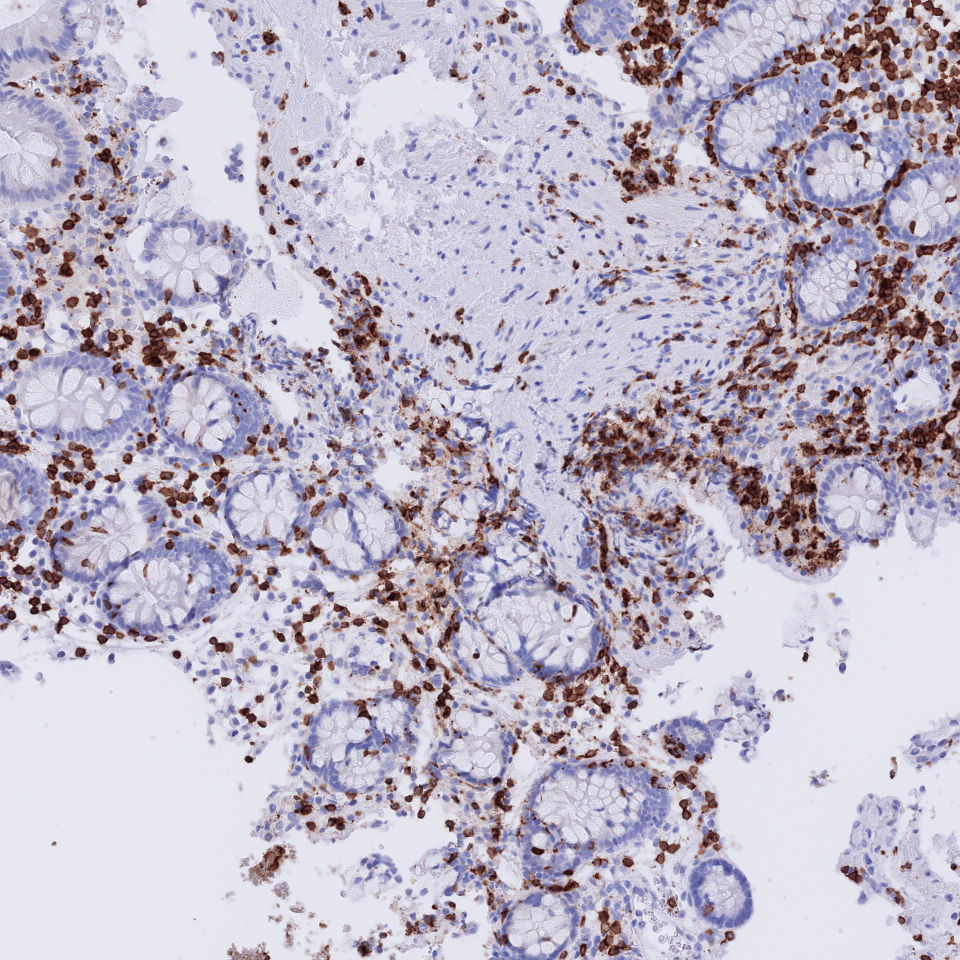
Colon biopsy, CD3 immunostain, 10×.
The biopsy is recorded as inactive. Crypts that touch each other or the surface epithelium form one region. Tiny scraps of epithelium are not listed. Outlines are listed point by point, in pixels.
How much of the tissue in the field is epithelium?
About 25%.
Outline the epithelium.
109,0 47,0 28,18 0,29 0,130 21,148 0,156 2,206 50,205 83,182 86,151 77,124 19,80 78,49 92,49 102,26 122,28
125,112 133,125 136,125 139,120 156,122 176,112 183,102 175,97 164,97 153,92 148,86 143,86 126,104
574,9 576,37 594,48 623,40 630,32 634,19 625,0 582,0
862,0 745,0 704,24 650,99 652,124 660,129 689,125 717,101 710,135 715,161 737,177 759,175 785,147 819,128 835,108 838,75 827,61 764,80 761,75 778,61 816,46
905,137 899,130 887,126 868,133 833,130 806,147 799,162 799,187 812,204 829,210 874,203 904,161
0,244 0,315 16,296 17,283 14,266
185,205 151,222 139,255 149,267 137,279 157,302 187,311 224,301 246,276 249,262 246,241 229,220 207,220
860,226 846,223 798,265 791,299 815,329 840,324 866,296 876,246
959,157 927,162 905,173 880,208 882,225 894,239 908,245 940,245 958,235
959,249 958,253 952,260 950,265 950,271 946,277 944,284 946,292 951,302 959,309
15,371 7,386 14,421 53,442 110,444 142,415 145,394 137,379 100,353 70,350; excluding 76,370 81,377 77,387 66,397 69,402 68,405 59,409 52,421 46,423 34,422 31,419 31,414 38,410 40,406 38,404 28,404 25,400 29,383 33,380 38,381 43,374 54,374 57,377 55,398 59,400 64,395 62,386 67,372 72,369
160,389 158,411 171,443 206,462 238,458 250,448 267,416 254,390 205,370 180,371
943,359 926,350 908,355 894,367 885,380 877,384 873,393 873,411 878,423 891,427 913,424 932,418 946,408 948,368; excluding 939,389 940,393 935,404 926,400 917,405 911,400 907,404 906,409 899,410 897,408 898,402 894,398 894,394 911,380 918,379 927,386 934,383
0,453 0,545 9,545 34,532 48,508 50,486 32,462
111,494 58,529 48,549 53,570 77,585 101,585 104,615 132,638 180,634 204,620 231,593 235,570 228,556 205,539 167,535 170,512 149,491 141,491 135,505 145,543 131,551 127,540 136,524 126,502
225,494 223,520 239,545 263,552 299,543 338,580 359,582 401,559 409,545 399,507 378,484 314,504 294,471 261,465; excluding 312,533 315,529 320,528 325,531 328,536 332,539 336,534 341,534 344,537 345,542 358,547 360,550 360,554 358,556 353,556 343,545 335,550 333,548 334,544 332,542 327,548 318,547 312,541
443,496 429,523 449,543 468,538 497,508 502,489 505,505 469,549 453,584 466,615 449,637 452,666 489,689 511,687 525,674 560,684 588,675 605,648 605,625 588,596 549,570 535,507 515,484 502,489 495,480
831,467 817,491 829,530 845,542 870,546 891,537 901,512 892,480 869,462 846,461
419,697 402,688 383,688 367,698 336,698 323,704 306,725 305,766 347,798 376,792 400,759 418,751 423,725
458,700 430,764 439,774 478,789 493,788 503,782 519,748 516,734 498,714 467,699
661,777 630,762 555,764 523,803 517,842 523,873 537,881 566,879 594,856 659,829 672,806; excluding 539,811 545,802 546,795 558,793 560,785 565,780 571,780 578,786 583,785 587,788 595,786 599,791 606,790 608,792 605,796 600,797 600,805 590,809 581,822 568,815 559,821 549,820 546,814 542,815
674,718 667,724 662,735 663,748 683,762 694,765 708,762 715,751 714,732 709,724 694,715
578,904 570,895 546,887 513,902 504,911 497,934 511,955 488,959 560,959 579,936
710,858 690,875 689,893 695,910 719,929 739,928 754,911 752,888 734,864 723,858